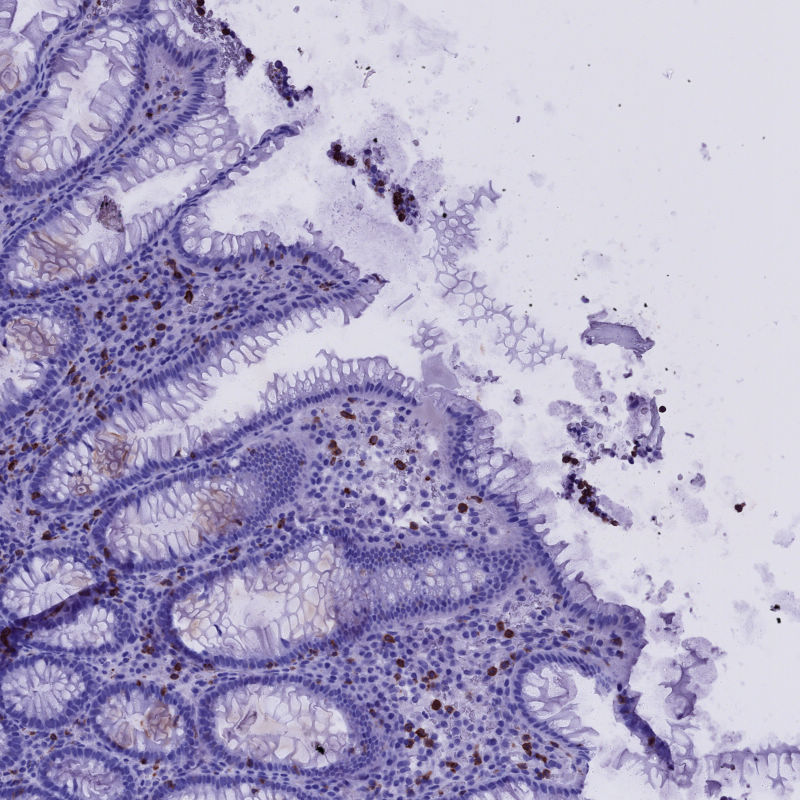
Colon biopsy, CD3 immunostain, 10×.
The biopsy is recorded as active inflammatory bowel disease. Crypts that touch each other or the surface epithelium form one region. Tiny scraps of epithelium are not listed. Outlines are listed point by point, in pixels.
Epithelium makes up about 55% of the tissue, in 11 regions, 8 cut by the border.
Epithelium:
0,0 0,114 42,88 0,144 0,184 16,201 60,189 115,144 159,68 178,73 188,91 177,113 4,244 0,299 47,299 97,282 168,230 177,255 196,269 270,270 296,262 341,286 243,318 140,379 44,459 28,487 35,509 86,511 159,472 218,455 284,418 345,399 418,409 438,435 440,468 494,514 502,529 497,540 371,545 343,527 314,525 272,550 204,571 173,589 156,614 160,633 206,668 283,666 369,633 498,603 536,579 575,623 614,633 626,645 626,661 616,677 563,652 530,656 512,682 522,717 572,751 587,772 605,750 579,714 576,678 591,680 597,695 614,696 621,723 641,748 613,751 602,768 619,772 633,763 652,789 666,796 687,791 694,799 701,768 695,743 699,681 714,660 696,638 682,643 683,652 669,660 658,684 670,722 667,735 657,733 639,712 642,692 632,687 649,645 646,618 596,594 590,572 581,567 591,561 583,538 570,555 568,541 550,538 557,497 538,484 541,467 499,443 492,415 462,391 436,355 416,378 383,356 323,352 319,366 291,378 276,375 259,394 258,408 218,427 192,423 214,397 217,379 234,375 239,364 259,364 304,324 310,332 330,317 347,325 379,293 342,249 321,237 291,240 269,226 244,233 212,226 212,202 285,144 282,130 258,138 241,130 227,104 222,51 189,33 169,0 119,0 116,11 52,51 97,0 49,0 17,30 19,0; excluding 197,170 197,174 185,190 184,199 176,206 160,204 151,210 135,213 128,218 123,214 118,201 121,194 130,193 146,182 166,173 176,171 182,174 190,168; excluding 102,59 107,79 100,85 98,91 89,102 86,120 73,125 68,133 62,133 60,125 65,113 70,108 70,99 76,86 83,81 83,77 90,65 95,60
482,187 471,197 459,200 454,208 442,204 430,215 428,223 435,245 433,251 425,255 435,266 438,297 444,301 461,300 461,305 470,310 467,319 471,323 485,321 485,280 461,260 479,245 477,217 485,207
75,305 23,306 0,319 0,430 46,398 81,351 87,320
309,446 291,435 264,440 215,465 127,494 93,529 95,546 124,573 153,573 200,561 253,535 300,501
0,578 0,611 14,622 15,635 38,649 110,656 133,639 133,619 102,597 98,562 77,546 32,551
136,780 114,758 92,748 69,746 54,750 42,761 39,776 45,790 18,783 0,788 0,799 132,799
91,670 76,660 49,654 0,664 0,705 8,713 0,712 0,771 11,767 22,753 17,723 53,730 73,722 97,687
386,755 384,733 360,702 298,674 239,677 207,693 197,708 153,682 113,683 88,717 107,745 142,763 178,760 197,734 214,757 236,768 350,777 375,769
799,745 780,742 757,749 746,747 723,751 713,760 712,775 706,780 705,793 714,797 731,787 735,778 745,786 747,779 753,775 763,776 774,789 784,787 789,780 799,780
151,799 326,799 310,794 292,783 282,783 265,777 217,777 203,774 164,782
435,799 591,798 587,796 586,789 588,785 586,783 546,783 537,782 527,776 507,775 498,780 481,783 476,787 471,787 467,790 463,790 456,795 447,795 442,798